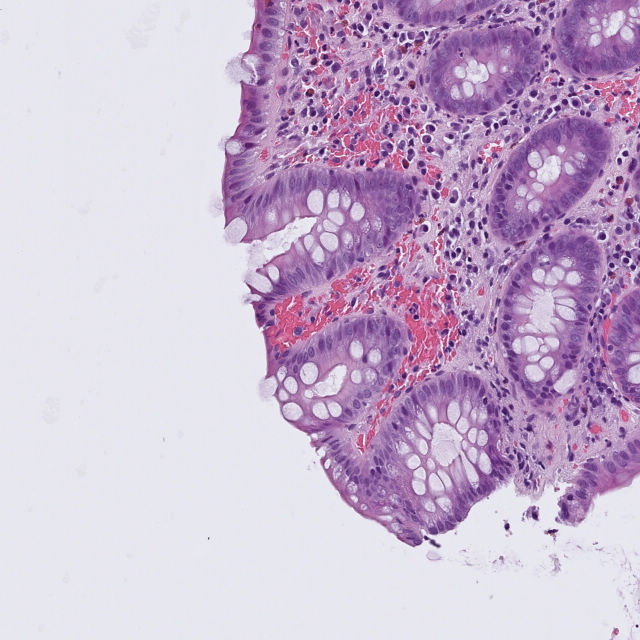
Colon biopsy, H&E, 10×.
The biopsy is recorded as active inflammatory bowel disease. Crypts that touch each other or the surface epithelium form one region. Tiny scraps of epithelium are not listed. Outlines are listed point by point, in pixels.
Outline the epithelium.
256,0 250,45 241,60 248,79 240,83 238,125 225,144 224,216 229,224 245,224 242,240 247,243 264,240 296,219 316,220 257,271 268,287 250,288 265,344 266,376 275,382 273,395 283,417 317,451 324,450 321,465 343,500 414,546 426,536 455,529 475,504 513,478 517,465 503,449 497,399 485,380 467,370 411,388 390,409 366,450 355,447 348,425 380,404 410,350 412,333 397,318 366,310 288,348 272,340 280,301 379,259 422,206 418,180 395,167 346,171 317,164 263,174 287,0; excluding 438,424 448,425 462,437 457,455 446,466 438,461 433,452 433,439; excluding 345,366 346,374 340,389 335,394 320,396 317,392 317,384 323,382 336,367
374,1 381,8 386,9 389,13 402,21 415,26 433,27 460,21 496,4 500,0
540,44 520,28 457,32 431,54 422,70 426,90 436,104 456,115 479,116 498,109 522,92 539,70
607,130 590,119 568,117 538,130 514,151 495,181 488,204 493,235 513,245 533,237 572,209 590,190 611,154 613,143
570,3 554,39 562,70 573,76 600,77 639,63 639,0
575,231 534,249 510,275 499,306 499,356 539,414 554,410 574,388 601,285 602,252 591,237; excluding 550,292 554,305 550,323 553,329 551,331 544,331 540,328 536,331 529,330 527,326 532,323 531,315 537,300 541,295
626,295 617,308 606,331 605,350 619,387 631,402 639,406 639,289
639,428 581,467 559,500 561,520 571,525 582,522 598,496 628,485 639,475
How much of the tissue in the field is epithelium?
About 50%.